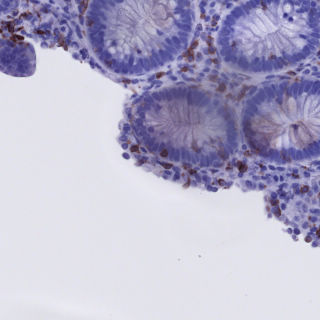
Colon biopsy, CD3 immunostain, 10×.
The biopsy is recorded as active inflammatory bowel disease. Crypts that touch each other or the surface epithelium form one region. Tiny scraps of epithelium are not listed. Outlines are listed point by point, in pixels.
Epithelium:
(0, 38) (0, 72) (12, 77) (29, 76) (36, 66) (34, 48) (16, 36)
(88, 10) (91, 47) (107, 68) (121, 75) (142, 75) (172, 61) (194, 24) (189, 0) (93, 0)
(139, 99) (129, 117) (130, 129) (151, 153) (199, 168) (218, 168) (234, 154) (237, 115) (218, 91) (178, 85)
(218, 38) (226, 63) (245, 73) (267, 74) (294, 66) (319, 45) (319, 0) (248, 0) (224, 20)
(319, 79) (274, 81) (249, 92) (240, 119) (254, 153) (277, 164) (319, 156)
Epithelium makes up about 55% of the tissue, in 5 regions, 4 cut by the border.